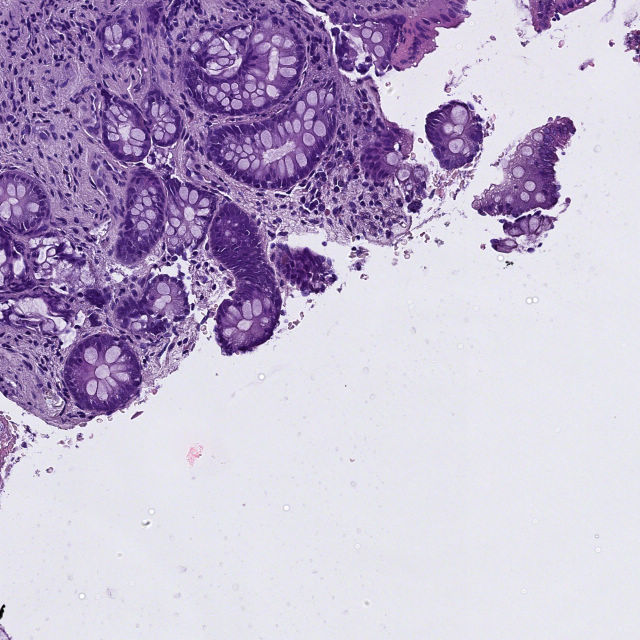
Colon biopsy, H&E, 10×.
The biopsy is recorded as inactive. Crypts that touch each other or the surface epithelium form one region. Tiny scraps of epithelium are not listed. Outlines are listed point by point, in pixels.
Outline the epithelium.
(121, 14) (110, 16) (96, 35) (104, 58) (115, 68) (137, 60) (144, 49) (137, 30)
(158, 88) (143, 97) (140, 107) (117, 96) (105, 101) (100, 112) (101, 137) (116, 159) (127, 164) (145, 159) (152, 149) (166, 148) (181, 139) (185, 129) (183, 116) (174, 101)
(299, 31) (270, 13) (200, 27) (180, 60) (182, 90) (199, 109) (228, 119) (276, 107) (304, 71) (307, 54)
(342, 86) (334, 79) (317, 78) (283, 111) (266, 120) (226, 123) (213, 129) (205, 143) (208, 158) (251, 188) (283, 191) (316, 168) (334, 137) (344, 99)
(471, 0) (430, 0) (413, 16) (361, 13) (336, 42) (339, 63) (346, 70) (407, 68) (435, 49) (440, 28) (465, 20)
(378, 126) (373, 136) (365, 141) (362, 168) (371, 180) (384, 187) (394, 187) (408, 204) (418, 206) (426, 190) (426, 170) (421, 164) (408, 162) (414, 146) (413, 138) (399, 126)
(452, 100) (432, 112) (425, 124) (431, 150) (440, 165) (447, 170) (471, 163) (484, 140) (481, 117) (471, 105)
(568, 118) (533, 131) (506, 167) (503, 182) (475, 204) (481, 215) (506, 218) (503, 230) (507, 236) (491, 241) (497, 252) (507, 254) (518, 250) (519, 238) (531, 238) (547, 229) (551, 219) (542, 211) (554, 207) (559, 200) (555, 169) (558, 154) (576, 132)
(535, 32) (542, 33) (561, 16) (582, 9) (594, 0) (528, 0)
(0, 175) (0, 322) (62, 334) (77, 319) (81, 291) (93, 271) (82, 251) (52, 222) (42, 184) (20, 170)
(134, 170) (114, 245) (117, 260) (133, 266) (157, 250) (178, 257) (208, 239) (213, 257) (235, 280) (230, 297) (216, 313) (217, 342) (231, 356) (267, 342) (279, 324) (283, 301) (257, 223) (236, 204) (223, 202) (194, 182) (163, 181) (147, 168)
(277, 248) (275, 262) (289, 282) (310, 293) (334, 284) (335, 276) (329, 258) (308, 248) (292, 248) (285, 243)
(98, 334) (81, 341) (70, 352) (62, 381) (79, 406) (109, 414) (136, 395) (143, 371) (137, 355) (124, 340)
(180, 277) (168, 274) (155, 276) (141, 291) (120, 302) (115, 313) (116, 321) (132, 334) (143, 337) (160, 335) (182, 323) (191, 306) (187, 288)
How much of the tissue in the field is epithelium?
About 50%.